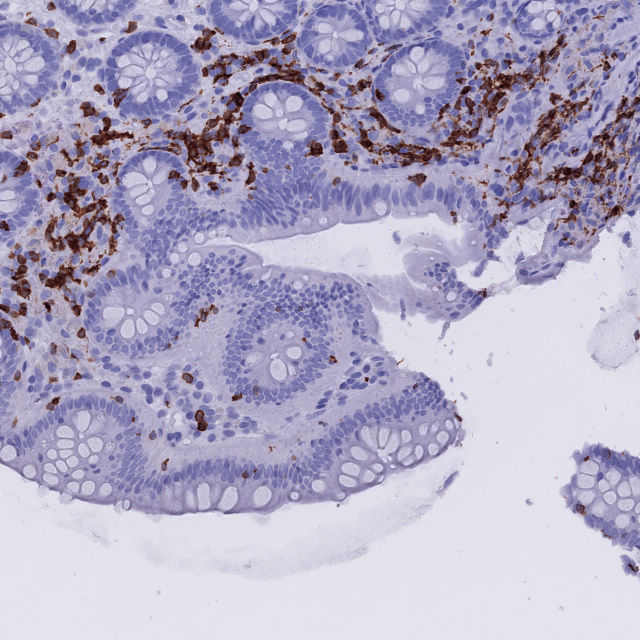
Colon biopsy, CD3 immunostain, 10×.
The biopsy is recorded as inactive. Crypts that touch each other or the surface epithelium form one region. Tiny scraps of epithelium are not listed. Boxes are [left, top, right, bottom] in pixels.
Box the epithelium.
[0, 81, 517, 517]
[0, 22, 62, 117]
[54, 0, 144, 28]
[101, 30, 202, 121]
[207, 0, 300, 46]
[295, 0, 468, 131]
[501, 95, 542, 139]
[513, 0, 576, 41]
[0, 148, 42, 244]
[563, 443, 639, 552]
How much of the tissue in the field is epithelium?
About 55%.